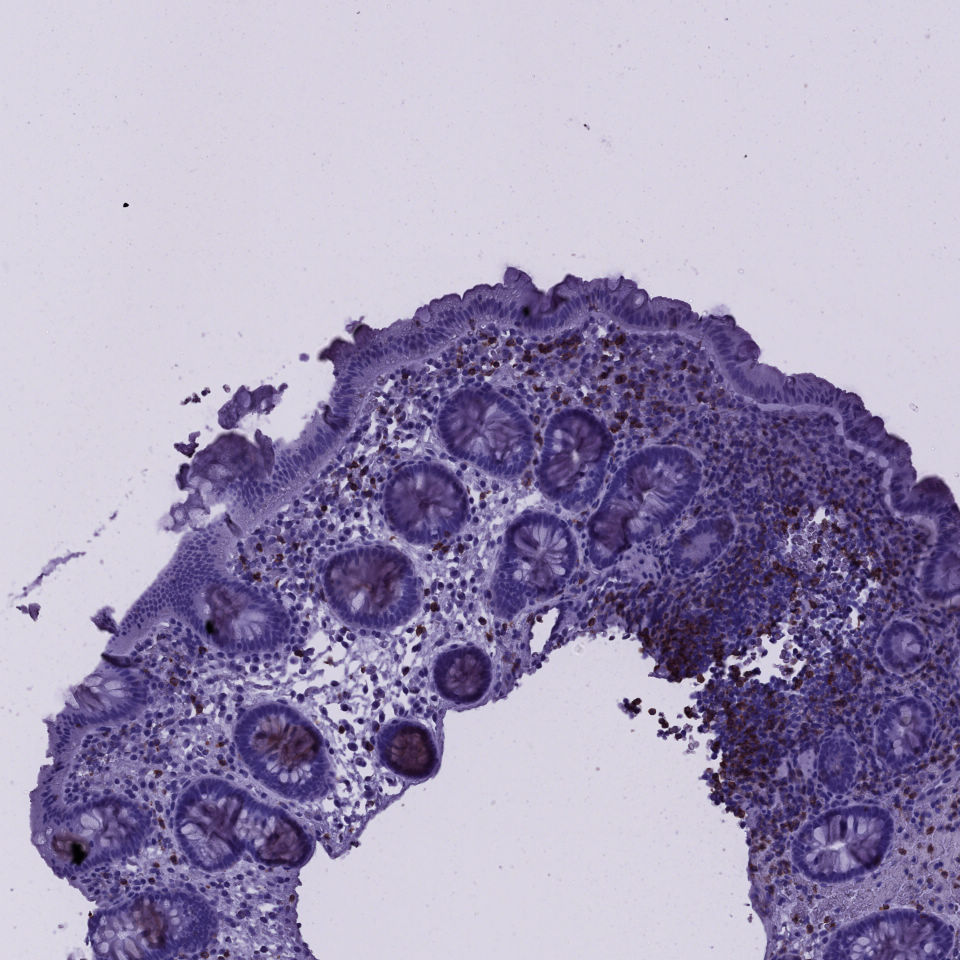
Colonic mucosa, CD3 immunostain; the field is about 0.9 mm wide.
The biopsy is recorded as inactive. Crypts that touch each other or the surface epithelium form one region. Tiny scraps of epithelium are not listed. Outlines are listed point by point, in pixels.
Epithelium:
(959, 508) (938, 479) (917, 480) (910, 450) (900, 446) (857, 395) (810, 374) (786, 375) (762, 363) (756, 344) (731, 317) (700, 314) (683, 301) (652, 297) (621, 272) (590, 280) (568, 273) (544, 292) (529, 272) (510, 265) (497, 284) (446, 295) (410, 319) (382, 329) (364, 327) (350, 340) (335, 341) (330, 348) (335, 378) (330, 397) (287, 446) (275, 447) (259, 432) (255, 444) (232, 432) (221, 434) (181, 469) (177, 482) (187, 496) (170, 510) (172, 530) (183, 536) (171, 561) (121, 620) (114, 620) (108, 607) (91, 619) (110, 635) (102, 661) (47, 725) (46, 756) (52, 763) (42, 766) (30, 796) (31, 841) (63, 877) (139, 854) (152, 832) (150, 817) (140, 804) (112, 795) (71, 806) (63, 796) (80, 740) (98, 726) (131, 720) (149, 706) (148, 692) (124, 654) (158, 624) (172, 619) (229, 654) (279, 648) (287, 637) (289, 617) (283, 607) (229, 571) (227, 560) (237, 542) (286, 506) (340, 447) (383, 373) (436, 353) (484, 321) (546, 334) (600, 314) (631, 329) (679, 330) (714, 354) (738, 392) (763, 402) (828, 410) (853, 444) (885, 464) (894, 509) (926, 519) (935, 530) (935, 548) (920, 576) (920, 591) (933, 602) (959, 596)
(422, 461) (401, 469) (386, 484) (383, 509) (388, 524) (403, 539) (432, 545) (464, 528) (469, 503) (451, 471) (439, 463)
(457, 392) (438, 414) (442, 448) (492, 477) (520, 477) (535, 454) (534, 432) (526, 416) (488, 388)
(559, 518) (528, 511) (508, 527) (487, 595) (495, 616) (514, 618) (530, 603) (554, 596) (572, 575) (578, 547)
(568, 408) (550, 420) (537, 476) (545, 496) (578, 511) (591, 504) (603, 487) (609, 434) (588, 411)
(688, 451) (649, 447) (626, 462) (588, 524) (593, 562) (615, 564) (634, 544) (657, 536) (681, 516) (701, 480)
(325, 564) (323, 583) (328, 604) (344, 623) (394, 630) (417, 614) (420, 581) (411, 560) (401, 552) (382, 545) (360, 546)
(730, 523) (725, 519) (711, 519) (684, 532) (673, 545) (673, 565) (684, 571) (703, 569) (729, 544)
(897, 622) (884, 634) (881, 654) (892, 669) (910, 671) (926, 658) (928, 643) (925, 635) (916, 626) (908, 622)
(259, 701) (234, 729) (242, 761) (258, 781) (283, 797) (323, 797) (332, 778) (323, 737) (294, 708) (275, 700)
(395, 722) (378, 737) (379, 759) (392, 772) (405, 778) (416, 778) (432, 764) (435, 743) (431, 733) (421, 724) (413, 721)
(438, 657) (433, 667) (433, 681) (438, 693) (455, 705) (480, 704) (492, 681) (492, 664) (486, 652) (480, 647) (458, 647)
(831, 737) (821, 745) (818, 751) (817, 771) (820, 780) (827, 788) (836, 792) (845, 792) (854, 780) (856, 753) (847, 741)
(927, 703) (910, 698) (892, 704) (878, 722) (877, 750) (893, 768) (912, 764) (927, 751) (935, 725)
(217, 913) (198, 894) (154, 889) (97, 911) (88, 939) (94, 959) (169, 959) (208, 946) (219, 931)
(178, 802) (174, 833) (195, 868) (225, 872) (247, 855) (271, 867) (297, 867) (312, 854) (296, 819) (221, 779) (196, 782)
(889, 813) (871, 806) (833, 809) (796, 836) (793, 861) (808, 878) (821, 883) (857, 879) (877, 868) (891, 846) (894, 822)
(953, 935) (932, 914) (912, 909) (885, 911) (841, 929) (823, 959) (948, 959)
Epithelium makes up about 35% of the tissue, in 18 regions, 3 cut by the border.